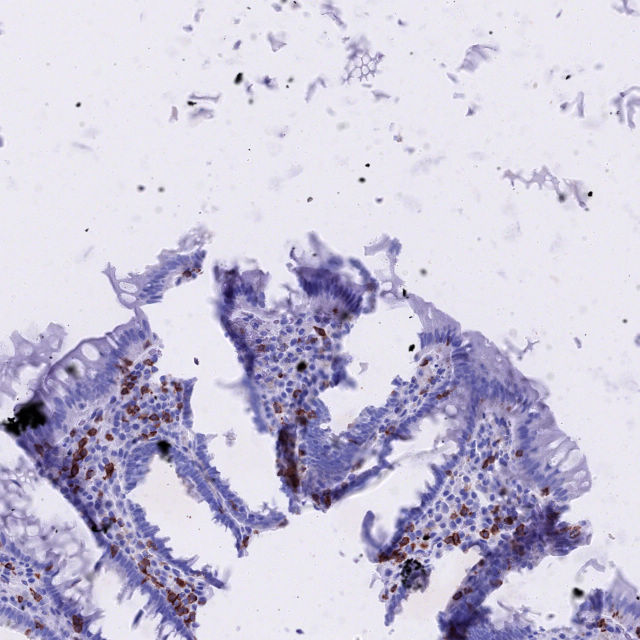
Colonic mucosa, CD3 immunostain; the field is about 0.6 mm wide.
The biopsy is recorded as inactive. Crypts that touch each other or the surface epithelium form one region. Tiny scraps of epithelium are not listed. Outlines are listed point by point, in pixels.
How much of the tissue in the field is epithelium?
About 45%.
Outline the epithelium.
212,232 191,229 178,239 176,249 164,248 156,256 158,262 147,265 142,273 131,271 118,277 116,268 106,264 102,273 121,306 133,312 132,318 102,337 84,339 39,376 28,399 4,427 16,443 33,455 43,454 80,415 114,391 119,377 154,342 142,307 159,303 167,290 203,268 207,255 203,246 211,242
220,277 220,321 229,319 236,310 265,317 316,311 325,317 355,319 375,310 378,299 390,308 406,302 422,326 417,335 421,348 437,351 451,363 452,376 384,437 376,464 333,495 338,502 344,495 364,489 372,480 380,481 401,466 404,459 428,460 425,464 433,482 426,480 424,488 415,493 417,504 399,509 391,533 378,525 374,534 372,529 380,517 372,510 365,514 361,538 370,556 383,561 393,555 462,462 478,422 490,410 502,412 515,422 516,468 521,480 545,498 541,530 555,544 552,552 566,554 590,539 590,527 585,522 562,521 563,514 571,509 570,501 591,488 586,456 559,428 546,402 550,392 525,377 485,337 463,330 455,319 404,287 381,287 355,258 333,255 324,266 304,264 295,271 300,289 289,289 278,300 271,298 270,307 265,292 270,279 262,270 233,268; excluding 443,416 445,428 444,432 435,437 430,450 422,450 415,453 409,452 392,461 387,459 387,457 393,453 394,448 392,443 394,441 413,441 416,438 416,434 421,431 420,425 424,419 428,419 434,425 439,423 438,416
194,376 183,380 184,425 196,442 196,458 204,467 211,482 228,503 231,513 228,514 207,481 197,469 195,463 175,446 163,440 155,443 146,443 134,450 125,465 124,486 128,494 143,484 143,480 151,472 151,464 154,457 157,456 160,461 174,468 174,472 184,487 187,496 198,503 205,502 208,505 213,521 231,532 234,538 234,547 239,551 241,549 241,534 232,518 233,515 242,524 259,530 284,527 287,524 287,516 283,512 269,507 265,501 260,505 260,510 250,510 244,500 237,495 237,492 229,488 229,479 221,478 216,467 210,464 214,455 208,452 208,442 217,434 204,434 195,432 192,429 193,411 190,401 194,384 197,380
0,469 0,548 42,573 52,601 84,638 108,639 102,635 101,626 91,630 91,626 104,617 104,611 94,601 95,582 103,569 114,574 121,584 116,596 118,603 130,600 135,590 147,598 134,616 133,628 137,628 143,618 152,620 159,615 155,639 168,639 171,635 180,639 197,639 137,565 107,539 89,516 85,518 85,525 95,546 101,550 96,560 86,547 87,537 83,531 78,532 69,524 45,523 22,505 25,495 19,465
127,501 132,520 153,552 186,574 198,577 208,584 219,588 226,587 229,579 228,574 225,574 220,578 218,576 218,570 213,570 210,564 195,569 193,565 197,561 196,556 174,557 172,555 173,548 166,544 169,541 169,538 157,535 160,529 156,524 152,524 146,518 146,512 143,511 143,506 131,499
398,388 384,404 366,406 338,433 328,424 330,411 319,397 301,412 296,445 297,474 307,494 313,497 324,493 365,455 378,427 398,402
0,602 0,626 16,630 29,639 63,639 39,619
428,571 422,570 415,572 411,579 402,585 393,597 383,618 384,623 387,625 390,625 393,623 395,616 398,615 403,609 402,602 407,598 409,593 413,589 418,589 421,591 426,591 428,589 430,574
535,624 522,611 506,607 501,615 485,603 503,584 502,580 494,580 484,589 470,594 456,607 450,622 456,639 527,639
579,606 582,613 607,615 617,620 639,638 639,592 625,578 617,576 606,589 593,590